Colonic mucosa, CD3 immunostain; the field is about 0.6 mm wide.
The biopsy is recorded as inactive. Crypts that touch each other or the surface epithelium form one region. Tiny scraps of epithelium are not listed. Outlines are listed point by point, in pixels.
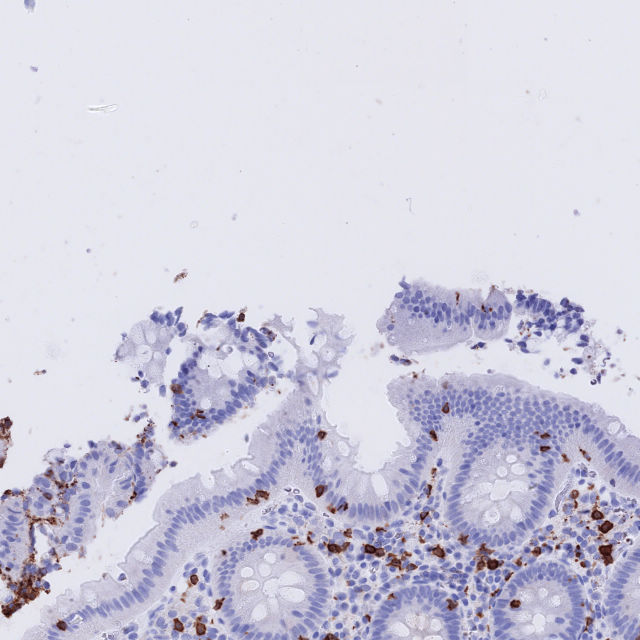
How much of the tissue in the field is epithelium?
About 70%.
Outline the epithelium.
(21, 639) (92, 639) (121, 627) (163, 594) (189, 546) (242, 521) (286, 488) (300, 489) (327, 514) (355, 526) (387, 524) (411, 507) (447, 444) (453, 446) (444, 518) (455, 540) (477, 548) (517, 547) (543, 524) (578, 457) (639, 499) (639, 438) (601, 406) (511, 374) (403, 374) (386, 389) (410, 443) (378, 470) (388, 489) (378, 496) (372, 472) (354, 466) (359, 444) (336, 432) (319, 404) (323, 384) (338, 372) (328, 369) (339, 367) (352, 338) (339, 335) (342, 316) (314, 309) (317, 317) (305, 322) (312, 330) (309, 345) (325, 336) (323, 348) (334, 353) (326, 360) (312, 350) (312, 367) (295, 338) (285, 334) (293, 331) (293, 318) (284, 323) (274, 313) (256, 329) (209, 312) (199, 323) (221, 336) (202, 338) (188, 333) (182, 307) (164, 313) (156, 307) (120, 334) (112, 360) (133, 362) (136, 374) (129, 379) (144, 393) (154, 384) (159, 396) (170, 394) (172, 440) (185, 445) (207, 438) (254, 407) (261, 391) (274, 391) (279, 379) (294, 388) (256, 429) (247, 456) (231, 467) (232, 478) (220, 468) (211, 471) (211, 488) (200, 474) (172, 485) (154, 509) (156, 524) (131, 547) (118, 576) (106, 572) (83, 584) (77, 597) (61, 594); excluding (482, 484) (484, 482) (494, 483) (496, 480) (507, 482) (518, 480) (522, 481) (528, 489) (524, 492) (511, 491) (504, 499) (492, 500) (488, 493) (482, 492); excluding (241, 353) (243, 367) (239, 371) (238, 377) (236, 379) (231, 378) (226, 375) (222, 371) (217, 362) (214, 366) (217, 367) (220, 372) (220, 375) (218, 377) (212, 376) (210, 374) (209, 369) (211, 367) (211, 365) (209, 363) (204, 368) (201, 367) (201, 360) (204, 354) (212, 356) (216, 359) (223, 360) (233, 351) (234, 347); excluding (191, 342) (192, 351) (179, 364) (176, 376) (171, 378) (167, 385) (163, 380) (166, 358) (172, 351) (170, 343) (175, 337); excluding (279, 332) (285, 339) (291, 343) (298, 354) (298, 358) (294, 368) (289, 369) (286, 372) (281, 370) (281, 365) (283, 362) (281, 357) (270, 350) (266, 350) (266, 348) (277, 339) (277, 334)
(377, 329) (389, 346) (404, 354) (428, 354) (471, 340) (502, 339) (513, 315) (524, 316) (539, 331) (574, 335) (583, 327) (584, 311) (581, 307) (560, 309) (524, 287) (500, 289) (492, 286) (483, 297) (475, 288) (448, 289) (422, 280) (407, 282) (402, 279) (401, 289) (378, 321)
(152, 435) (129, 446) (101, 441) (79, 458) (61, 451) (29, 487) (6, 491) (0, 500) (0, 576) (11, 576) (20, 567) (27, 548) (37, 542) (37, 531) (47, 539) (48, 549) (39, 559) (49, 573) (60, 571) (61, 559) (72, 553) (85, 558) (87, 544) (97, 536) (96, 520) (116, 520) (140, 503) (167, 467) (168, 458)
(222, 548) (213, 565) (214, 605) (232, 636) (310, 639) (319, 630) (333, 583) (308, 542) (255, 528); excluding (264, 585) (268, 580) (277, 579) (287, 571) (294, 572) (301, 578) (296, 586) (305, 593) (304, 599) (300, 602) (293, 602) (278, 593) (274, 597) (270, 597) (263, 592)
(459, 603) (448, 592) (428, 584) (403, 587) (391, 593) (376, 610) (369, 639) (463, 639)
(577, 574) (550, 560) (518, 572) (492, 603) (492, 637) (579, 639) (590, 608)
(639, 541) (615, 567) (605, 588) (606, 620) (621, 639) (639, 639)